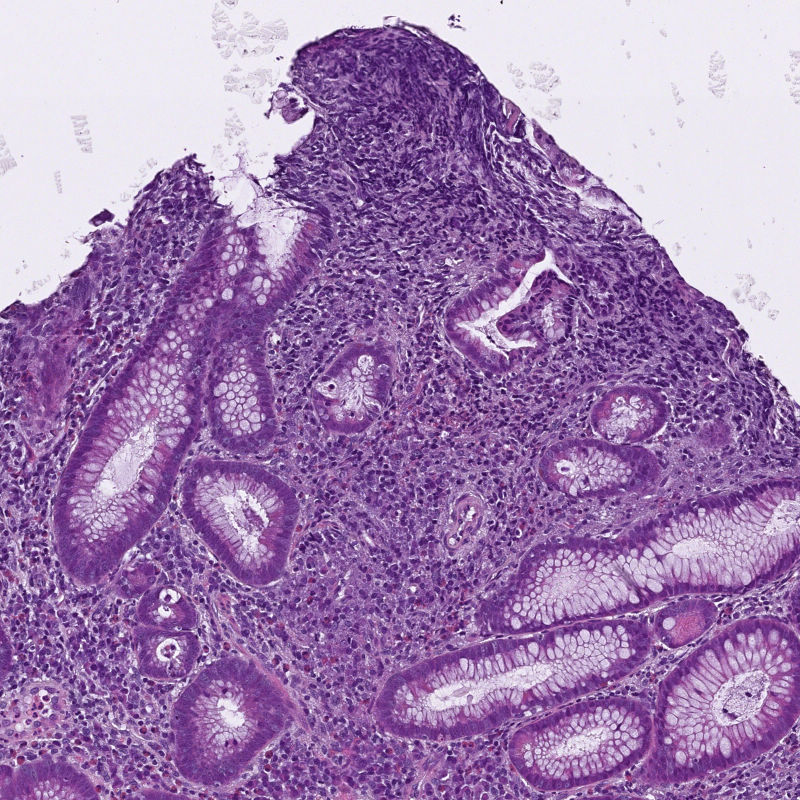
Colonic mucosa, H&E; the field is about 0.7 mm wide.
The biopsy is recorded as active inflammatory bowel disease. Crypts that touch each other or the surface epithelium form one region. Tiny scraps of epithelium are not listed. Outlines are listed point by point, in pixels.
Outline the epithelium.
323,204 302,209 273,266 254,226 240,226 224,208 211,210 197,253 106,389 62,473 56,549 81,583 101,581 160,518 204,406 213,439 247,455 272,441 279,425 266,331 335,243; excluding 151,428 154,435 152,451 141,465 137,480 129,489 100,504 99,486 108,465 133,436 145,428
538,253 521,250 509,253 498,262 485,280 468,290 446,312 444,326 450,339 477,366 493,374 510,372 522,363 550,354 566,343 573,333 577,316 576,290 551,269 542,271 532,282 525,296 527,302 521,302 500,316 496,322 498,330 506,338 534,342 534,346 505,351 508,356 506,358 489,350 478,338 472,338 467,330 456,325 457,322 472,321 482,312 506,300 519,286 527,270 543,260
60,339 51,341 41,355 41,398 47,405 56,402 69,374 71,353
384,343 352,345 320,379 312,401 324,427 355,434 379,418 388,403 396,367
196,461 182,486 182,510 238,580 255,587 276,580 301,509 292,489 252,462; excluding 223,496 234,497 238,493 244,493 254,499 260,506 260,509 264,511 263,516 254,511 250,514 259,532 254,547 246,541 245,537 231,521 229,513 225,509 225,503 221,499
799,476 688,500 616,538 537,544 475,616 508,638 394,674 377,700 379,725 407,739 465,738 622,680 653,638 616,615 685,594 743,595 799,559; excluding 552,669 545,679 528,688 501,686 487,692 475,702 469,700 464,704 454,704 444,709 436,709 429,705 430,696 444,687 485,683 524,667 546,666; excluding 673,547 676,544 683,541 688,541 693,539 702,539 707,542 710,546 714,547 716,549 716,551 715,552 706,551 703,553 694,553 689,557 684,557 675,554 673,552
664,399 642,386 624,385 608,391 591,413 599,438 569,438 549,447 539,462 541,479 572,500 648,491 663,466 636,444 663,427 669,412
722,419 713,419 703,424 695,433 695,440 700,445 710,449 727,445 731,440 732,432 730,426
0,620 0,687 5,682 13,664 11,642
141,562 118,579 121,595 142,597 134,632 138,664 156,679 184,678 201,648 196,605 183,591 163,585 155,567
799,639 770,619 737,622 669,675 654,719 629,698 591,699 523,726 510,740 509,758 544,792 617,777 647,753 639,773 657,787 745,763 770,750 799,716; excluding 600,740 599,744 591,750 582,748 578,754 568,753 560,756 557,754 557,749 561,745 566,744 571,738 583,735 588,738 596,738; excluding 760,672 768,686 762,705 753,716 726,724 711,716 715,697 726,683 747,672
711,603 705,600 686,600 673,603 661,610 656,616 654,623 656,635 663,643 675,650 690,645 702,637 713,625 716,613
0,765 0,799 100,799 90,779 68,763 46,759 19,769
248,657 233,655 209,665 172,709 175,763 196,784 209,787 238,778 293,723 296,707; excluding 220,699 231,700 237,706 237,710 243,715 244,722 242,725 231,727 224,721 221,716 221,709 218,706
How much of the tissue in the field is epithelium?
About 35%.